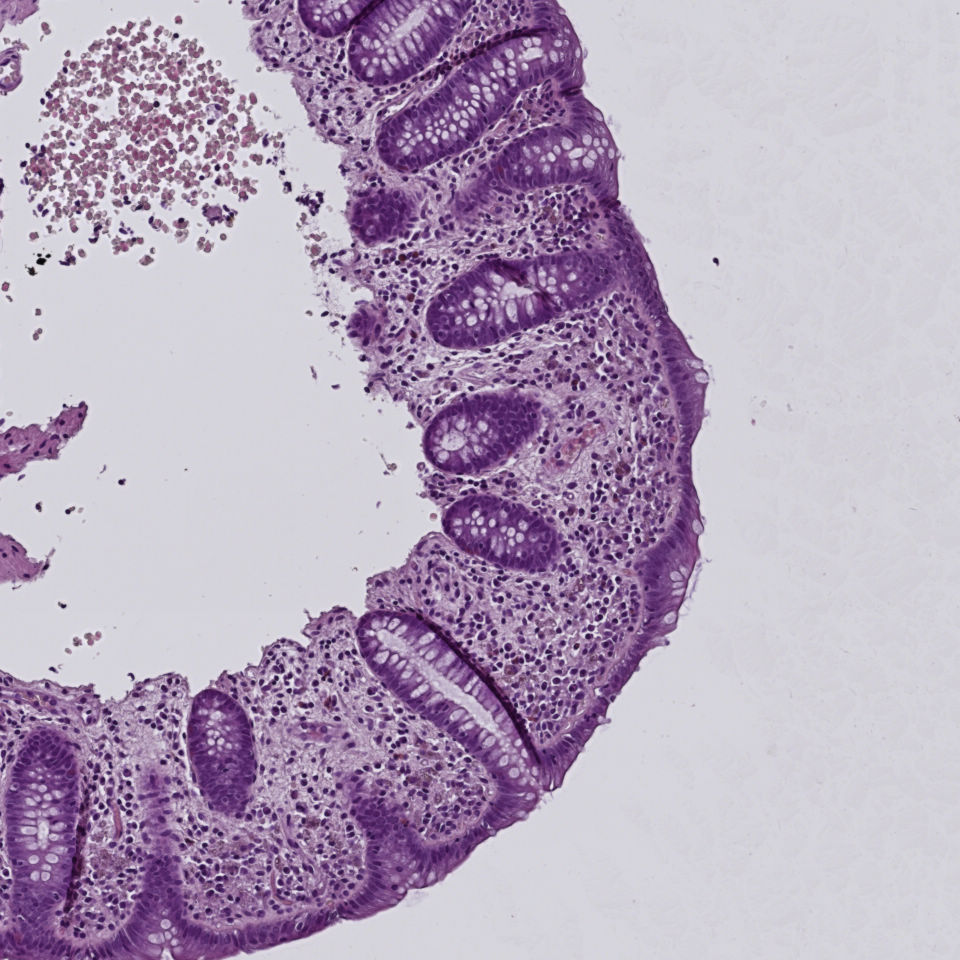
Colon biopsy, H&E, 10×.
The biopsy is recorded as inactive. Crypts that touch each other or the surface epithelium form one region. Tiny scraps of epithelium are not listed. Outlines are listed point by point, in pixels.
Epithelium:
556,0 529,0 527,25 483,45 422,102 382,125 376,147 395,172 422,169 468,149 524,90 546,82 555,85 566,120 508,145 479,177 454,194 450,209 462,221 510,191 583,186 601,210 603,244 535,258 481,261 433,300 426,326 441,346 467,351 499,345 614,290 624,290 635,300 660,354 679,433 671,465 676,499 671,520 658,544 635,563 644,599 637,631 570,728 540,747 493,677 441,627 401,610 365,614 355,633 369,668 406,706 479,761 494,796 484,814 460,834 428,843 397,801 384,796 362,771 351,771 341,789 365,842 361,885 345,900 260,922 212,927 189,916 170,781 149,767 137,781 150,848 133,913 106,938 67,937 57,926 57,908 77,888 85,867 83,840 76,830 79,764 64,733 51,724 38,725 22,744 3,799 13,886 10,919 0,929 0,959 224,959 306,939 387,910 410,891 442,881 481,844 525,820 545,794 562,784 642,661 676,630 701,554 704,526 694,483 694,445 706,413 710,378 670,317 654,265 623,207 620,152 601,111 585,95 581,43
298,13 322,38 352,30 350,67 361,81 387,86 428,66 477,0 298,0
412,189 364,192 351,210 350,226 357,237 371,246 401,235 419,207
377,304 361,306 350,316 345,326 347,337 364,349 374,346 383,334 385,321
543,404 516,389 454,402 425,431 426,458 435,468 460,476 498,468 532,441 543,421
443,515 443,529 458,549 508,570 532,574 559,556 556,528 519,503 475,494
209,689 195,697 189,711 188,756 212,807 238,820 245,814 257,776 254,728 236,700
Epithelium makes up about 35% of the tissue, in 7 regions, 2 cut by the border.